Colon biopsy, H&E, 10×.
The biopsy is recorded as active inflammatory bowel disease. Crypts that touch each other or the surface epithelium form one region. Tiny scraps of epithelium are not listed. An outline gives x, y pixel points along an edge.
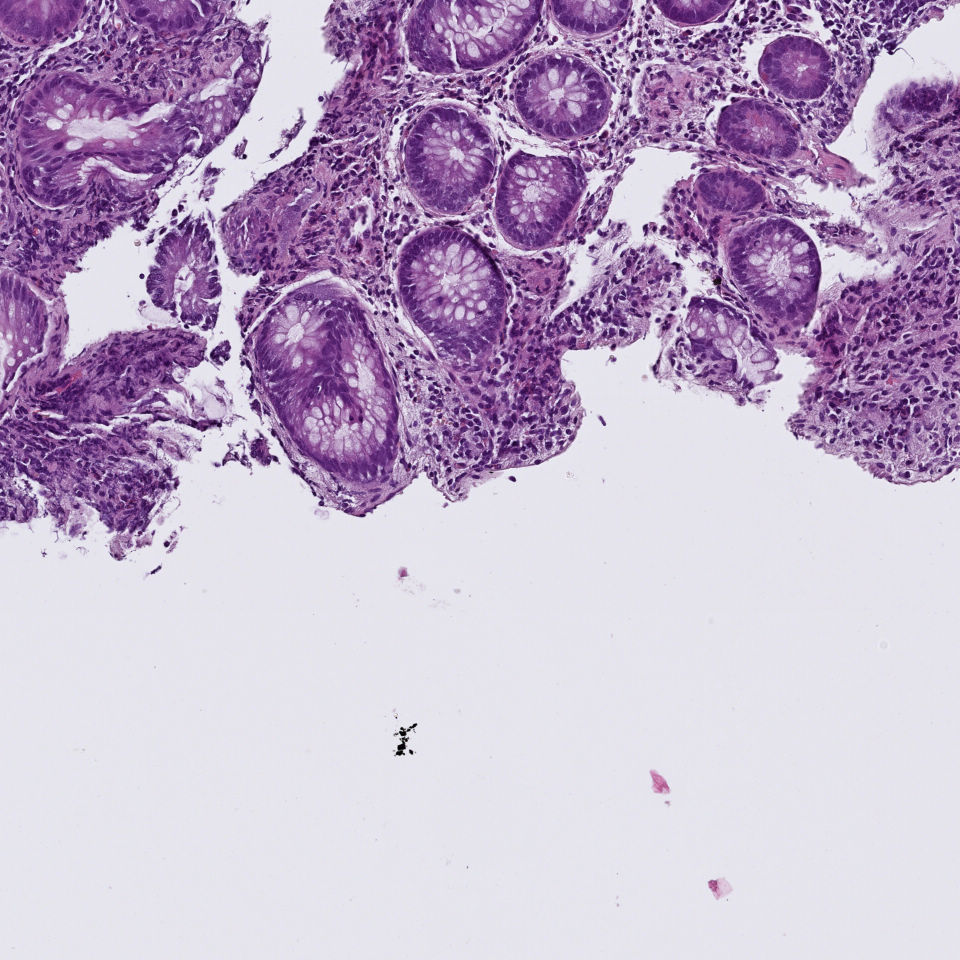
Epithelium makes up about 30% of the tissue, in 19 regions, 7 cut by the border.
Epithelium:
(0, 23) (19, 40) (52, 42) (79, 22) (86, 0) (0, 0)
(263, 41) (249, 41) (234, 70) (199, 75) (170, 113) (149, 121) (146, 102) (78, 74) (52, 75) (19, 109) (25, 191) (53, 207) (142, 199) (167, 165) (211, 152) (238, 126) (260, 83)
(122, 0) (140, 23) (164, 36) (198, 27) (218, 6) (218, 0)
(434, 106) (418, 120) (407, 141) (408, 188) (427, 207) (455, 215) (470, 206) (490, 182) (496, 147) (471, 112)
(409, 57) (436, 75) (488, 68) (520, 48) (542, 17) (544, 0) (423, 0) (405, 28)
(519, 75) (514, 102) (525, 122) (539, 133) (571, 140) (592, 134) (607, 120) (611, 97) (599, 72) (584, 61) (546, 55)
(550, 10) (554, 19) (568, 31) (594, 37) (620, 27) (629, 15) (633, 0) (550, 0)
(663, 15) (671, 21) (699, 26) (720, 15) (734, 0) (657, 0)
(719, 116) (718, 132) (739, 152) (779, 161) (799, 149) (800, 135) (794, 122) (767, 103) (744, 99) (726, 107)
(767, 46) (758, 66) (766, 85) (794, 100) (813, 100) (824, 93) (832, 79) (833, 65) (823, 46) (795, 35) (781, 37)
(959, 87) (950, 80) (913, 82) (905, 89) (890, 94) (883, 106) (898, 114) (929, 116) (938, 113) (949, 100) (955, 98)
(187, 216) (158, 246) (146, 291) (156, 307) (185, 328) (209, 331) (216, 327) (220, 306) (215, 300) (222, 293) (216, 246) (203, 221)
(428, 229) (414, 237) (400, 256) (398, 294) (446, 365) (469, 373) (483, 364) (496, 345) (508, 305) (507, 286) (493, 254) (477, 238) (457, 227)
(580, 158) (518, 152) (507, 162) (499, 179) (494, 210) (507, 241) (519, 249) (535, 251) (556, 239) (587, 184)
(696, 185) (696, 190) (704, 204) (715, 212) (731, 216) (746, 215) (766, 206) (768, 202) (759, 183) (745, 173) (732, 168) (718, 168) (705, 172)
(737, 232) (726, 258) (740, 290) (777, 325) (797, 328) (809, 323) (823, 272) (811, 237) (784, 218) (769, 218)
(12, 271) (0, 271) (0, 338) (7, 347) (2, 359) (0, 422) (11, 382) (20, 367) (43, 350) (51, 324) (45, 304)
(308, 283) (267, 314) (254, 355) (302, 454) (365, 489) (386, 477) (399, 450) (398, 388) (366, 308) (331, 281)
(693, 298) (684, 320) (692, 353) (713, 362) (721, 375) (743, 388) (772, 381) (778, 362) (774, 335) (725, 303)